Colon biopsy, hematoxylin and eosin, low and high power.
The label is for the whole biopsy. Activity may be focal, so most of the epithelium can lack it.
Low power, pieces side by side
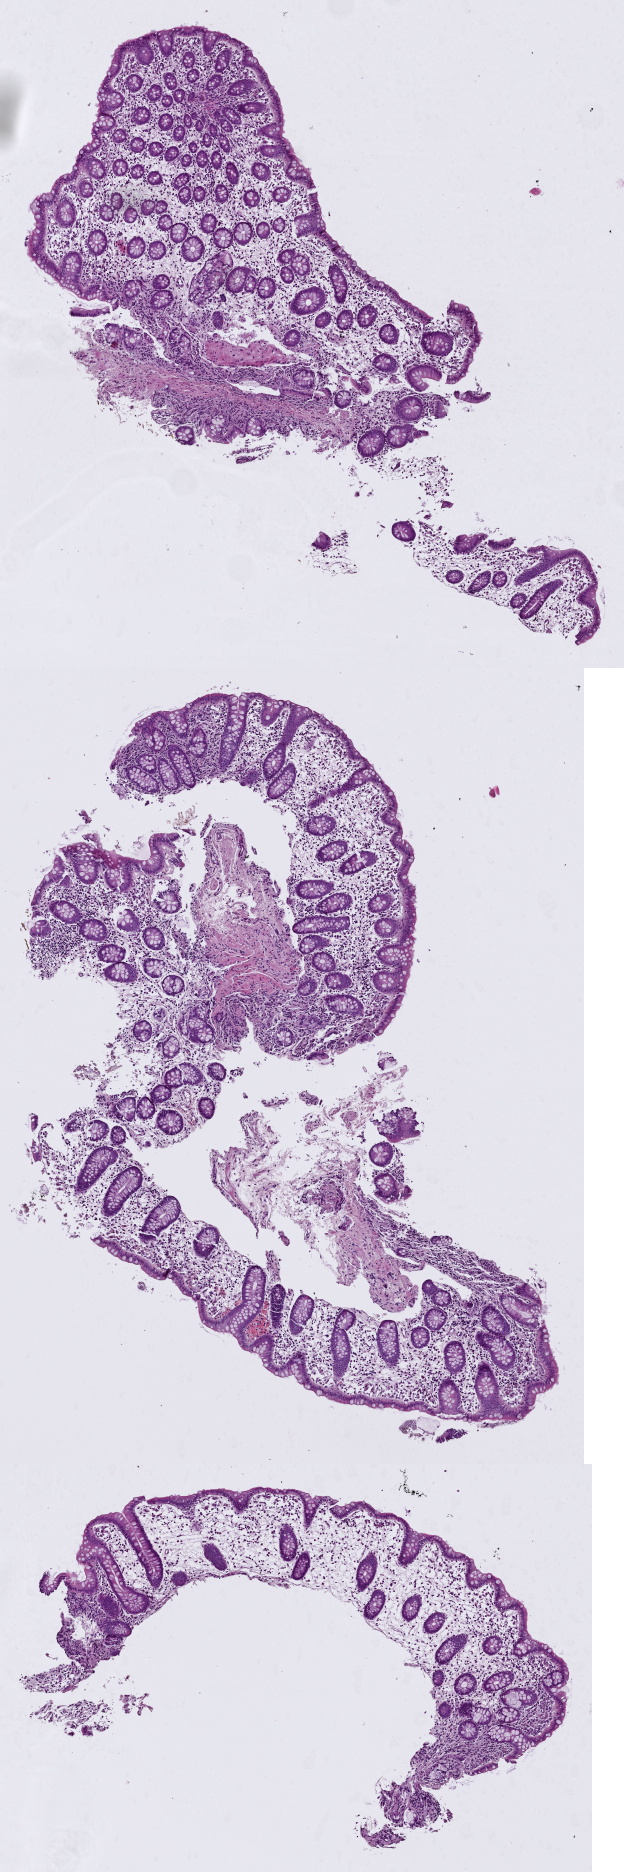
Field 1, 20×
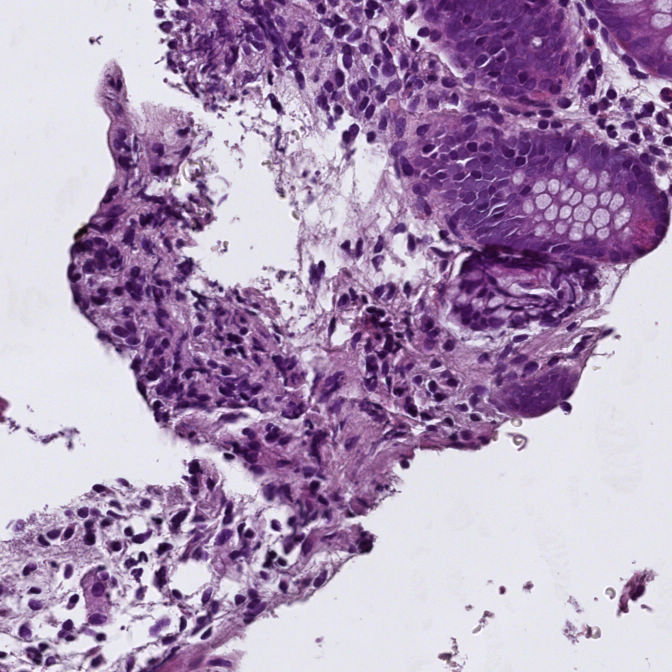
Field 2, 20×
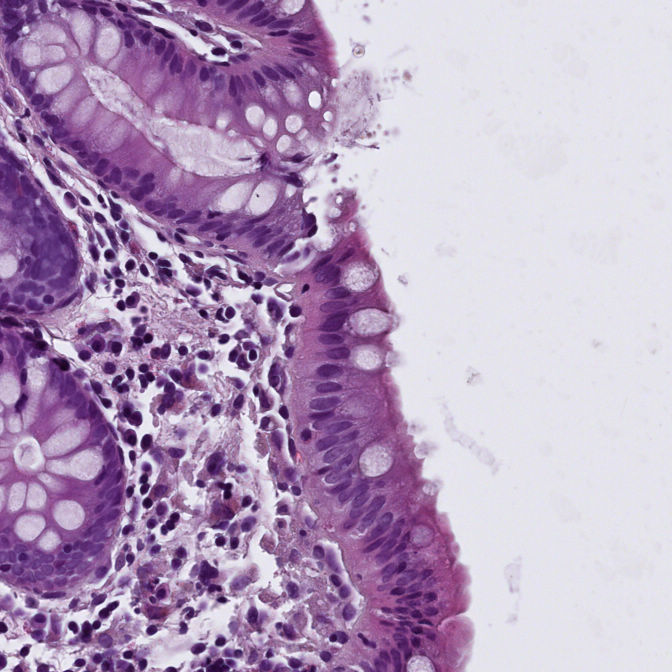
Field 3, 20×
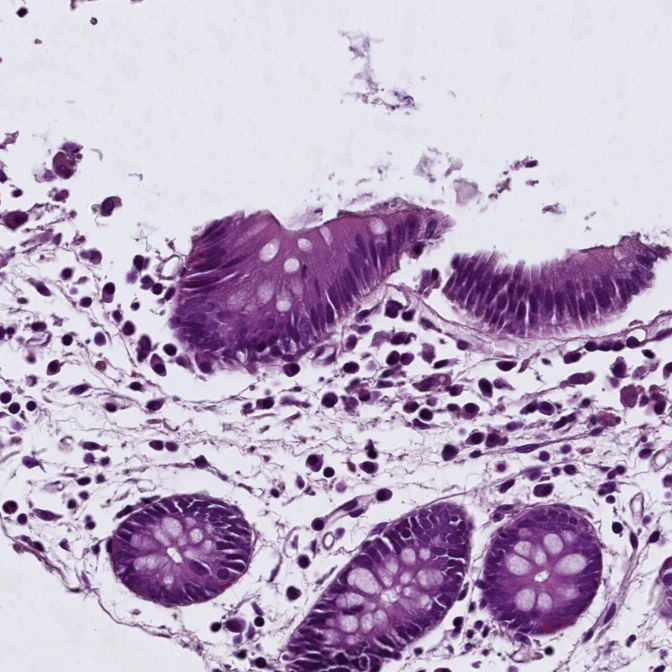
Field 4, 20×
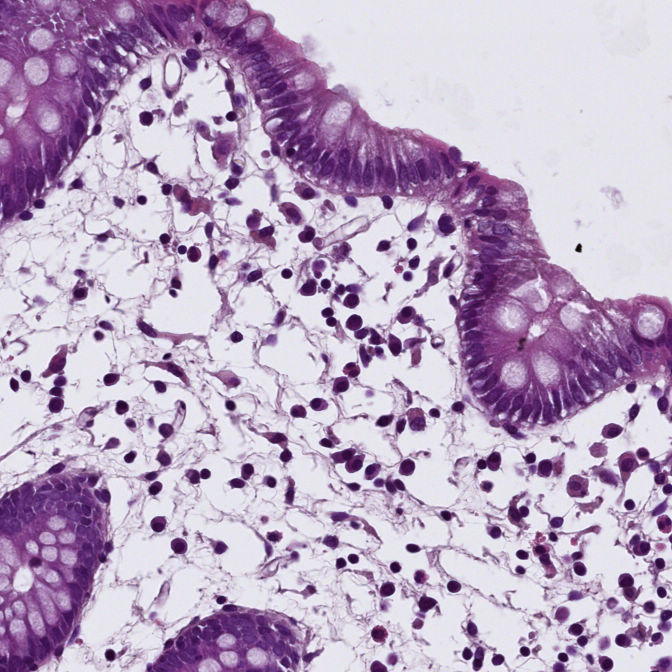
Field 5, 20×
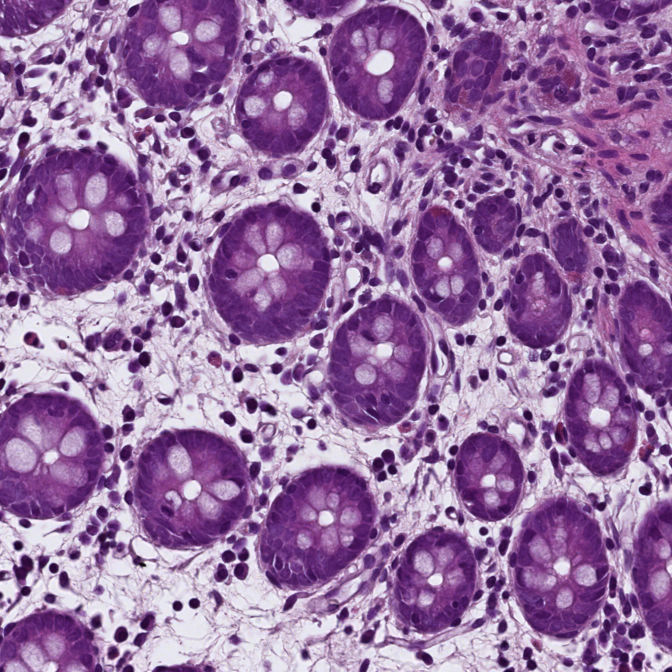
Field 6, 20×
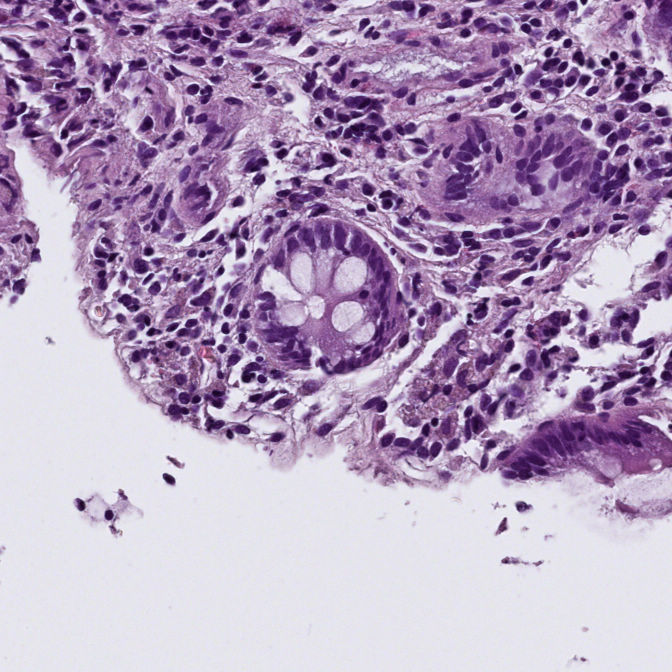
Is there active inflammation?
Inactive: the epithelium is free of neutrophils.